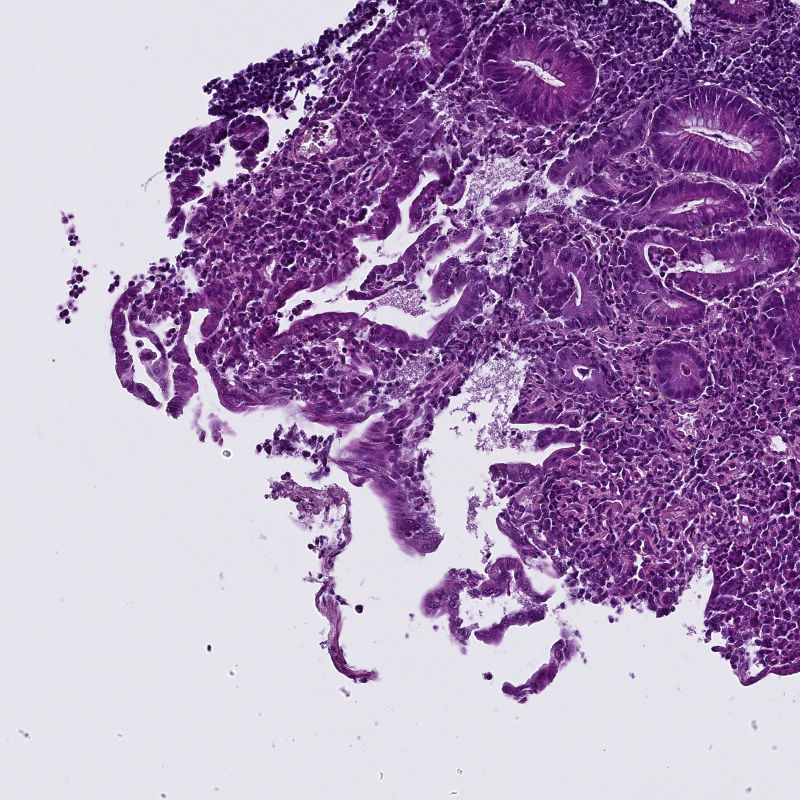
Colon biopsy, H&E, 10×.
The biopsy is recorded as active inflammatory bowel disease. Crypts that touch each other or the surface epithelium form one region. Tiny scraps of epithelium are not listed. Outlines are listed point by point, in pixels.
Epithelium makes up about 30% of the tissue, in 21 regions, 5 cut by the border.
Epithelium:
270,139 268,127 261,118 238,114 224,117 202,129 194,128 181,136 179,143 184,149 202,153 209,144 218,144 228,138 242,166 251,170 258,164 257,155 267,147
443,124 434,131 420,154 406,162 391,179 381,204 370,221 344,231 335,250 337,261 320,272 303,274 290,282 271,302 271,310 276,311 300,291 312,293 327,288 351,273 359,262 359,252 353,240 358,237 385,240 400,221 399,205 426,171 438,179 424,187 412,202 409,224 414,227 422,218 423,211 439,200 446,206 443,215 449,219 451,226 444,233 444,221 432,224 396,262 376,265 359,289 349,291 347,297 355,301 369,301 395,288 403,288 408,292 418,287 417,275 426,269 428,263 443,255 451,245 470,239 472,229 457,221 458,211 454,208 466,189 466,179 458,172 463,164 456,152 449,160 440,153 445,131
459,10 448,0 433,0 399,15 361,64 357,93 403,102 432,85 467,43
497,33 483,52 481,70 509,113 545,126 569,120 588,106 597,74 573,44 533,23
718,86 685,90 657,111 649,129 645,110 574,144 548,173 555,185 587,194 579,209 589,219 646,229 626,244 626,289 637,313 657,327 694,324 704,317 707,301 766,280 794,259 791,238 773,228 711,241 691,238 746,214 742,196 722,184 680,179 631,192 605,176 607,161 638,146 648,129 655,159 666,169 740,185 762,181 782,155 778,129 745,97; excluding 647,256 653,254 659,248 671,248 676,251 682,259 698,265 700,269 698,271 687,271 670,275 662,283 652,274 647,263
703,0 718,18 745,27 768,18 775,8 774,0
201,169 190,170 184,168 170,184 172,207 168,213 168,217 173,221 170,236 173,238 178,236 185,225 187,218 183,206 202,194 203,191 198,186 200,178 204,175 204,171
534,185 524,184 501,193 486,212 487,219 504,227 516,224 527,211 529,198 536,189
547,240 534,261 534,278 546,309 575,330 603,326 612,312 593,261 561,237
796,164 785,165 776,174 773,180 774,186 779,192 786,196 795,195 799,192 799,166
129,282 128,288 113,308 110,331 115,351 116,373 129,392 151,406 158,405 152,392 135,380 134,360 128,350 126,331 135,338 146,338 155,348 154,350 143,349 138,354 138,358 147,375 160,387 162,394 168,400 168,413 175,417 183,411 199,388 197,371 191,364 192,359 184,338 189,330 191,314 205,309 207,314 200,327 202,341 194,352 199,363 210,374 221,405 232,412 250,412 258,406 287,403 291,394 289,391 257,392 246,388 236,379 230,380 223,377 217,369 215,354 222,343 229,338 224,328 218,328 232,295 228,283 215,282 200,293 181,301 179,307 181,326 177,343 167,351 159,336 139,321 138,313 146,302 141,286 133,281
513,285 502,274 480,273 452,258 434,278 432,292 435,296 448,300 458,294 459,299 425,336 409,334 393,326 377,323 356,312 324,312 298,320 282,333 278,332 277,321 267,318 253,345 260,356 271,360 302,335 347,327 367,333 374,340 392,348 424,351 442,345 465,321 473,317 483,305 485,293 505,297 512,292
546,364 546,378 549,383 572,394 600,394 613,382 609,366 587,348 566,348 555,361
663,346 653,360 658,387 664,395 685,402 697,398 710,378 707,362 698,351 685,343
799,286 773,293 761,316 764,331 773,345 791,357 799,357
307,399 305,405 298,408 299,412 313,423 334,427 338,438 376,412 385,412 378,422 343,448 334,461 355,485 367,484 382,499 392,532 406,551 422,556 433,552 442,538 428,516 416,509 394,471 397,423 405,415 406,407 377,404 364,413 334,415 324,401
526,400 521,401 515,407 511,416 513,421 522,425 539,424 545,427 536,437 536,448 542,450 555,444 570,444 571,446 555,451 542,465 510,462 494,466 492,468 493,475 504,482 526,484 534,478 556,470 563,461 574,456 581,448 583,432 569,430 564,427 562,423 565,417 557,410 547,406 535,405
517,557 503,556 494,562 489,562 483,575 470,569 452,568 447,573 444,582 426,596 423,601 423,610 434,618 447,616 451,633 460,643 465,644 471,633 469,629 462,626 463,621 459,617 461,592 465,591 473,599 479,597 496,598 509,594 511,583 514,580 517,588 535,604 546,602 550,598 550,594 541,594 535,590 532,582 525,574 522,562
544,610 542,608 529,609 516,613 511,617 505,617 490,629 478,631 476,636 485,642 498,640 501,637 503,631 511,625 534,623 542,620 545,616
575,645 567,638 561,638 552,646 552,655 549,662 544,664 526,683 519,686 505,683 502,687 511,687 512,699 519,704 526,703 530,695 539,694 553,682 559,670 577,652
799,660 783,666 766,666 757,675 749,677 743,683 745,686 750,686 770,674 788,676 799,673